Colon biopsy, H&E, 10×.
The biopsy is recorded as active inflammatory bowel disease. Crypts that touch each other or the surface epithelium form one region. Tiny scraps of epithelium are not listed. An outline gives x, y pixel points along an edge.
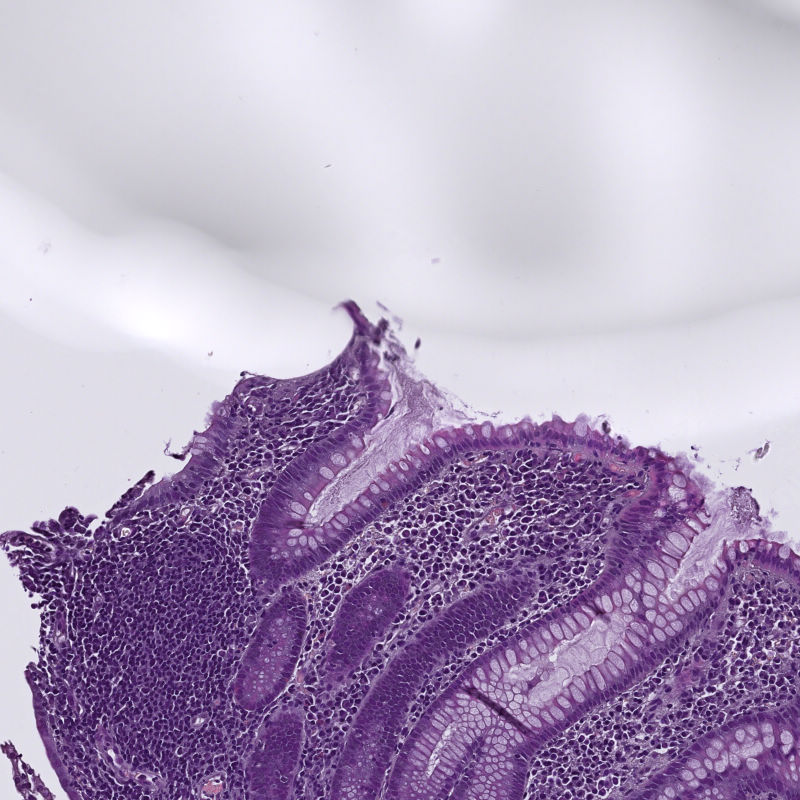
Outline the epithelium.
274,381 265,376 253,377 242,381 221,402 216,402 212,406 209,425 188,446 190,458 183,469 151,486 131,504 114,512 106,528 112,530 143,510 175,505 197,497 228,456 235,435 247,417 247,398 255,390
250,546 252,573 266,585 305,577 451,464 482,451 547,445 649,474 643,494 613,525 597,580 462,672 414,727 384,799 522,799 535,754 679,651 722,606 738,571 766,570 799,584 799,554 762,534 732,541 713,537 697,558 707,572 687,580 680,591 672,589 691,548 714,525 705,490 689,462 654,447 632,447 582,417 498,425 487,420 432,430 391,460 354,499 316,518 313,507 366,453 367,437 394,397 393,370 371,344 365,314 351,300 344,309 356,326 351,364 358,371 361,404 349,422 279,475 260,509; excluding 623,623 621,630 616,635 615,642 600,662 591,665 580,674 574,674 563,685 542,684 543,677 549,675 556,668 552,657 557,650 589,631 595,623 601,623 604,626 600,632 604,638 614,630 620,621
296,590 282,595 266,612 242,660 234,694 245,710 267,707 294,672 308,626 307,603
403,572 397,569 377,572 345,598 327,646 323,679 327,683 342,682 386,633 410,589
532,573 514,569 455,603 392,660 355,721 330,782 329,799 377,799 409,705 425,677 513,619 536,592
27,670 23,676 32,695 37,728 46,749 47,756 55,768 61,786 70,799 80,799 77,792 71,786 62,769 61,762 55,753 54,743 48,728 47,708 39,684 33,673
296,714 278,715 259,737 247,766 252,799 288,799 304,736
799,688 785,706 738,716 696,739 624,799 751,799 766,792 799,799
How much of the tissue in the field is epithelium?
About 40%.